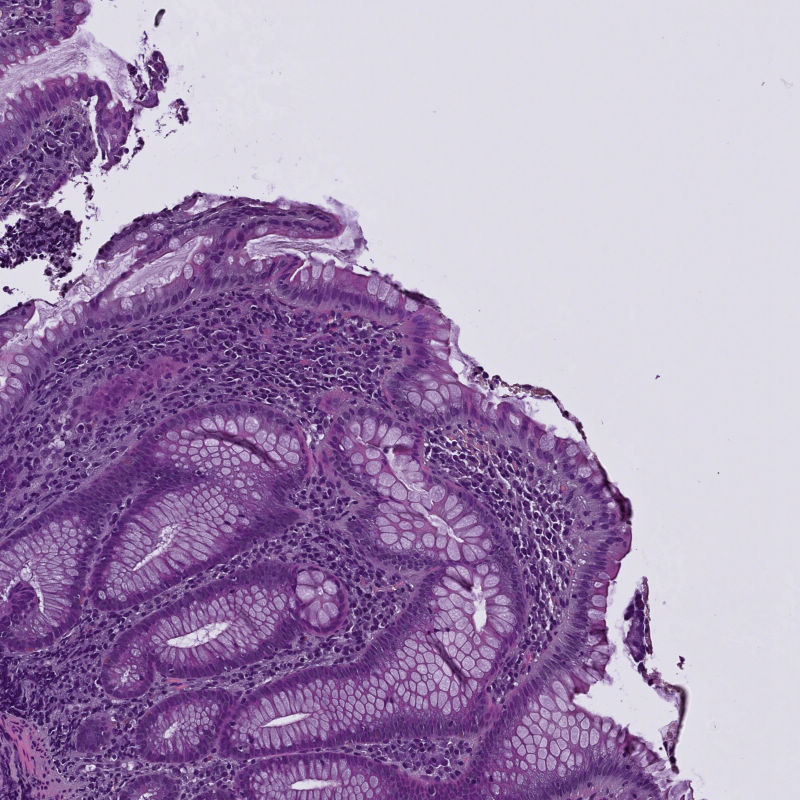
Colonic mucosa, H&E; the field is about 0.7 mm wide.
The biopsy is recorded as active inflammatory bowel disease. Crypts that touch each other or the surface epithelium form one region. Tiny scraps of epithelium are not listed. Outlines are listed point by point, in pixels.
Epithelium:
89,0 56,0 53,16 43,26 0,37 0,164 48,118 76,105 93,107 105,146 118,150 125,144 134,117 105,82 70,72 28,85 4,83 12,69 27,69 32,60 70,39 90,13
0,316 0,437 71,348 213,291 272,286 405,335 386,385 397,413 345,406 320,457 353,496 347,540 416,574 409,602 349,664 244,696 163,700 135,731 145,760 258,758 237,777 242,799 687,799 648,743 577,703 615,651 607,612 633,541 629,502 584,444 460,380 432,299 331,259 246,248 337,238 336,215 251,198 193,215 195,192 99,250 98,269 118,273 92,298; excluding 480,738 463,774 448,780 419,779 363,755 329,751 343,744 371,744 392,739; excluding 453,423 474,425 555,464 585,500 569,619 501,703 492,700 491,684 526,628 525,583 497,519 425,457 427,432
136,387 129,378 117,378 91,391 85,409 93,415 112,416 128,403
16,456 8,456 0,462 0,517 17,492 24,468 23,462
298,425 274,408 236,400 196,406 149,431 0,545 0,641 28,653 77,624 100,538 132,494 90,579 91,601 106,612 149,601 286,530 312,469
344,584 312,563 270,560 188,592 123,634 105,658 99,681 109,696 126,701 142,695 157,676 203,680 271,657 300,636 323,636 341,626 348,612
640,593 636,594 623,616 630,623 624,643 637,662 643,660 653,650 650,619 647,616 649,606
107,721 100,718 91,718 84,723 75,740 75,749 81,754 91,754 98,751 108,742 112,733 112,729
180,788 174,779 164,773 153,773 128,783 119,799 177,799
Epithelium makes up about 60% of the tissue, in 9 regions, 5 cut by the border.